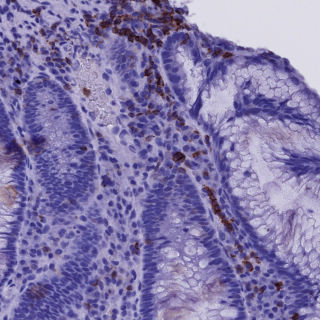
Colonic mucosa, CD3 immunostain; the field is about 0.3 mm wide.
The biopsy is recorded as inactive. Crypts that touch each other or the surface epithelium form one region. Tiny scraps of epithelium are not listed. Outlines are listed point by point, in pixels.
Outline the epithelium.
0,98 0,296 16,264 28,196 27,157
42,78 25,90 23,124 45,205 55,219 66,219 81,212 94,195 96,156 67,87
114,38 108,43 105,50 108,63 124,87 138,92 142,87 139,57 132,46 122,38
170,36 165,73 212,139 236,218 283,280 288,319 319,319 319,95 270,53 210,60 188,34
96,226 90,224 82,229 58,270 19,298 10,319 68,319 83,305 85,289 103,247
164,165 139,201 141,319 249,319 240,282 193,180 179,167
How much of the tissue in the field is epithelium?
About 55%.